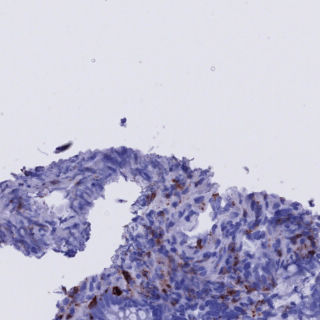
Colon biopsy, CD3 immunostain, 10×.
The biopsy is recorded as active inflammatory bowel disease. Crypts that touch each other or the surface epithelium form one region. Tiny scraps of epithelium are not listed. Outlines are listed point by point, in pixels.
Epithelium:
133,160 127,159 119,153 109,152 83,169 83,176 79,180 78,187 69,203 70,208 74,212 80,212 87,208 110,183 135,171
89,310 89,319 182,319 171,317 153,299 117,292 103,294
319,275 311,295 302,302 269,308 256,319 319,319
Epithelium makes up about 10% of the tissue, in 3 regions, 2 cut by the border.